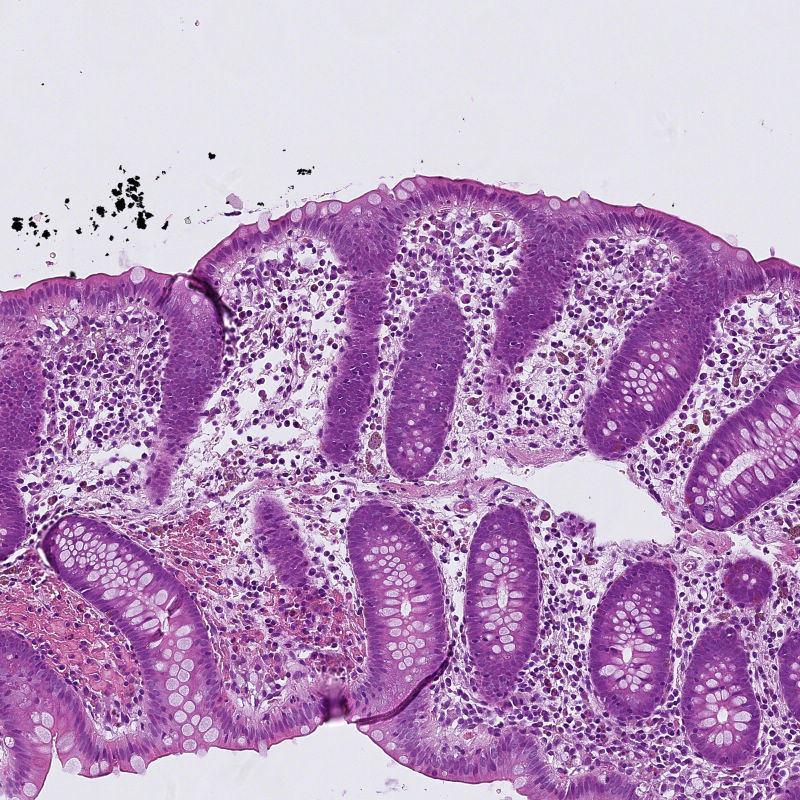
Colon biopsy, H&E, 10×.
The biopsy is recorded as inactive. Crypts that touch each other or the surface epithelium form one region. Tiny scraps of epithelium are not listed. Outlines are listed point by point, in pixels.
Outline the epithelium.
799,267 775,257 758,261 702,227 639,204 615,205 589,196 563,199 471,179 417,175 350,201 310,201 263,224 241,224 188,274 140,267 118,275 49,277 0,291 0,336 23,336 57,310 101,315 140,302 166,321 170,354 162,381 160,446 145,482 150,501 158,507 168,497 205,404 221,381 226,333 221,286 226,275 251,254 295,234 323,242 353,274 348,333 326,400 321,443 325,455 338,464 358,451 360,426 374,393 387,271 405,228 429,212 496,212 520,229 511,292 496,314 493,381 500,385 554,323 569,294 576,259 590,239 649,238 679,257 677,275 631,326 586,409 585,439 595,453 611,459 632,449 678,410 696,381 720,312 747,296 799,297
28,351 11,356 0,372 0,563 24,540 20,472 45,419 46,384 39,361
444,294 427,302 403,344 386,416 388,462 411,481 429,473 440,458 467,355 465,318
799,359 729,418 699,454 684,495 692,515 706,528 721,531 799,481; excluding 755,457 753,462 728,484 724,484 722,482 722,474 731,467 733,462 738,457 745,454 750,454
664,799 610,770 559,776 521,730 474,746 435,736 432,688 447,664 443,583 419,531 378,501 361,506 347,528 368,642 364,673 351,684 318,684 264,712 247,712 225,690 208,628 186,586 124,535 78,514 55,522 42,550 59,578 129,640 146,690 145,718 133,732 107,738 49,663 0,628 7,750 0,796 37,798 54,757 77,761 90,779 134,774 160,758 211,747 267,749 340,720 399,764 435,780 508,781 527,799
264,496 254,508 254,534 280,583 303,601 310,601 312,585 302,539 279,500
509,505 484,517 466,569 469,650 479,692 494,705 513,689 540,628 538,555 525,515
655,561 627,569 593,618 589,670 604,707 622,720 650,714 669,684 677,585
717,625 694,648 681,711 698,753 715,765 735,768 750,762 755,753 761,713 743,642 731,628
742,557 728,565 724,575 724,586 734,601 746,606 756,606 769,597 773,574 769,566 758,557
799,629 785,640 779,652 779,681 786,704 798,721
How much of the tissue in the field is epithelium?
About 45%.